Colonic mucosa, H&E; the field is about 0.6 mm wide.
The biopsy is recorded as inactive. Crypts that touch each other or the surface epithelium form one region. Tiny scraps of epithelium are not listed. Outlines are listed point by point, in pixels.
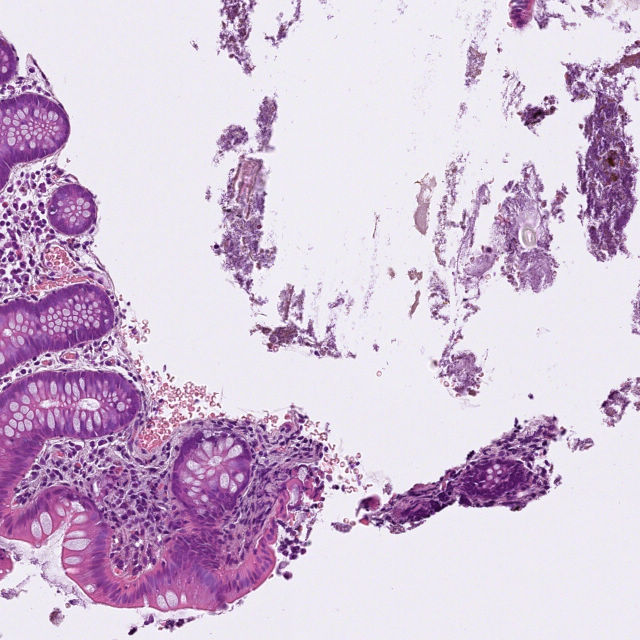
Epithelium:
(42, 95) (25, 93) (0, 101) (0, 192) (18, 166) (55, 154) (69, 138) (67, 113)
(13, 48) (0, 48) (0, 86) (9, 82) (18, 70) (19, 60)
(536, 0) (510, 0) (510, 18) (515, 27) (523, 29) (530, 23) (534, 14)
(66, 184) (58, 188) (51, 197) (48, 218) (57, 231) (76, 237) (84, 234) (96, 222) (98, 208) (92, 193) (78, 184)
(0, 395) (0, 536) (40, 546) (62, 531) (61, 563) (69, 577) (98, 604) (128, 609) (147, 606) (164, 613) (225, 609) (269, 577) (277, 561) (280, 529) (288, 529) (289, 521) (302, 510) (303, 497) (315, 502) (322, 498) (324, 472) (306, 464) (292, 467) (259, 540) (235, 565) (225, 557) (220, 523) (250, 482) (251, 450) (243, 437) (230, 429) (197, 430) (182, 442) (170, 477) (171, 491) (189, 526) (151, 570) (138, 578) (125, 578) (112, 569) (111, 526) (87, 494) (77, 488) (53, 487) (25, 508) (14, 508) (12, 497) (49, 441) (91, 440) (127, 426) (142, 404) (137, 390) (112, 371) (67, 369) (32, 374)
(106, 292) (97, 285) (80, 283) (56, 290) (39, 301) (16, 299) (0, 305) (0, 378) (43, 353) (64, 351) (105, 336) (116, 320)
(462, 477) (463, 491) (484, 501) (515, 494) (529, 482) (523, 465) (502, 455) (483, 457)
Epithelium makes up about 30% of the tissue, in 7 regions, 5 cut by the border.